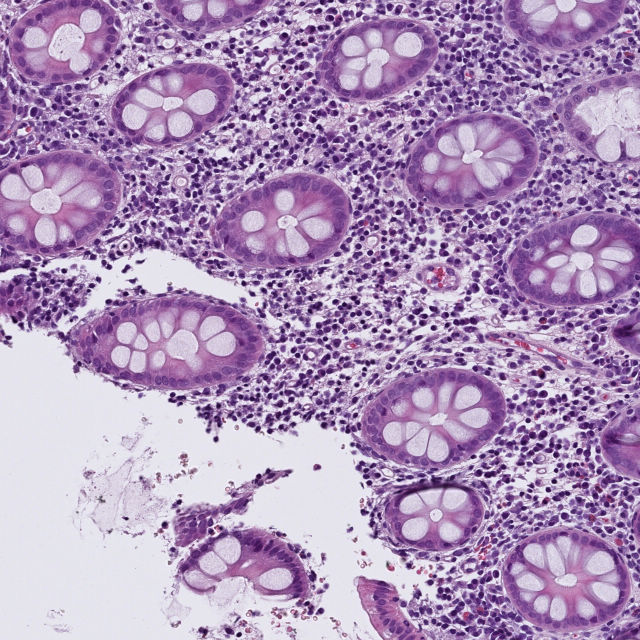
Colon biopsy, H&E, 10×.
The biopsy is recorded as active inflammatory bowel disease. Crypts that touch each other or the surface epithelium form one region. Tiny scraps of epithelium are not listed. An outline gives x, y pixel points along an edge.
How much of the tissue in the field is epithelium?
About 35%.
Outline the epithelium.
(0, 83) (0, 133) (10, 123) (13, 114) (13, 106) (9, 93)
(109, 5) (100, 0) (53, 0) (32, 10) (12, 34) (14, 64) (45, 85) (66, 84) (94, 74) (121, 36) (121, 22); excluding (66, 25) (76, 26) (84, 37) (78, 52) (87, 62) (85, 66) (77, 70) (72, 68) (70, 58) (58, 59) (50, 54) (50, 44) (56, 31)
(227, 73) (212, 63) (171, 65) (148, 72) (118, 94) (112, 107) (113, 122) (131, 141) (142, 146) (166, 148) (185, 143) (212, 127) (227, 110) (233, 93)
(157, 4) (179, 26) (210, 34) (237, 25) (270, 0) (157, 0)
(435, 38) (426, 26) (404, 18) (362, 22) (327, 50) (320, 72) (338, 95) (375, 101) (404, 90) (430, 68); excluding (398, 39) (405, 34) (414, 35) (416, 39) (420, 42) (419, 51) (414, 55) (400, 54) (396, 50) (396, 43)
(536, 142) (511, 118) (469, 114) (440, 125) (418, 144) (408, 162) (406, 184) (417, 198) (445, 207) (499, 198) (531, 175) (538, 157)
(506, 20) (524, 44) (564, 51) (608, 30) (626, 0) (507, 0)
(639, 73) (614, 76) (588, 83) (579, 88) (563, 105) (562, 120) (571, 138) (581, 149) (605, 165) (639, 163) (639, 152) (631, 152) (629, 141) (626, 138) (620, 138) (617, 143) (617, 155) (611, 159) (606, 159) (600, 150) (600, 142) (605, 137) (605, 133) (602, 131) (595, 133) (585, 117) (579, 112) (579, 109) (590, 100) (599, 97) (616, 98) (625, 90) (631, 91) (639, 105)
(117, 175) (98, 159) (77, 152) (46, 154) (0, 174) (0, 239) (46, 256) (85, 244) (118, 208); excluding (32, 196) (40, 193) (43, 190) (56, 190) (61, 204) (55, 212) (41, 212) (32, 205)
(346, 194) (312, 174) (273, 179) (223, 210) (216, 240) (230, 256) (257, 268) (316, 262) (344, 235) (350, 218)
(639, 228) (599, 213) (546, 226) (517, 247) (512, 276) (528, 296) (554, 306) (608, 301) (639, 281)
(19, 277) (7, 282) (0, 282) (0, 316) (16, 313) (29, 304) (29, 296)
(70, 334) (75, 351) (95, 372) (163, 391) (237, 381) (263, 349) (249, 319) (192, 298) (135, 303); excluding (188, 331) (196, 339) (196, 351) (193, 354) (186, 355) (182, 359) (174, 357) (169, 350) (169, 343) (174, 340) (174, 336) (180, 331)
(504, 397) (492, 382) (467, 370) (427, 371) (386, 388) (365, 410) (361, 430) (397, 463) (442, 470) (497, 433) (506, 414)
(638, 311) (635, 314) (621, 320) (613, 331) (613, 336) (619, 345) (639, 356)
(245, 482) (237, 488) (231, 488) (228, 493) (231, 497) (229, 503) (221, 503) (218, 506) (207, 502) (195, 503) (176, 512) (173, 521) (175, 545) (184, 547) (203, 538) (210, 527) (230, 512) (243, 514) (248, 508) (248, 502) (253, 500) (255, 492)
(403, 488) (385, 509) (392, 531) (402, 543) (433, 552) (449, 551) (465, 544) (482, 522) (483, 505) (467, 486) (435, 478)
(639, 405) (631, 414) (612, 426) (602, 438) (602, 447) (607, 460) (617, 470) (639, 479)
(179, 569) (184, 584) (197, 594) (226, 579) (245, 579) (260, 594) (301, 603) (309, 593) (298, 558) (260, 529) (224, 530) (195, 549)
(359, 579) (361, 603) (381, 639) (427, 639) (403, 615) (398, 591) (392, 583) (365, 576)
(505, 562) (502, 575) (516, 606) (531, 622) (559, 632) (584, 630) (614, 617) (631, 592) (619, 555) (604, 541) (577, 530) (554, 529) (528, 538)